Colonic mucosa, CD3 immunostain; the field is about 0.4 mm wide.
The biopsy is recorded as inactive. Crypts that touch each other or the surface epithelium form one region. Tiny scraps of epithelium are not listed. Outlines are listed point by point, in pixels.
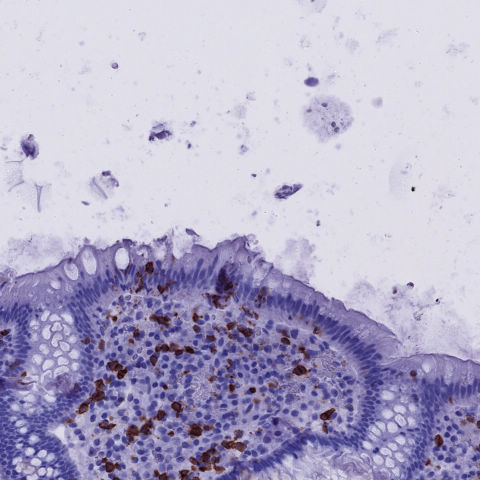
Epithelium makes up about 45% of the tissue, in 1 region, 1 cut by the border.
Epithelium:
479,361 406,351 386,326 239,238 180,248 170,239 86,244 36,272 0,275 0,331 14,333 13,359 0,372 1,475 81,479 57,430 93,388 102,355 96,312 127,291 235,304 305,327 358,373 357,414 347,431 302,433 216,479 414,479 442,415 479,405